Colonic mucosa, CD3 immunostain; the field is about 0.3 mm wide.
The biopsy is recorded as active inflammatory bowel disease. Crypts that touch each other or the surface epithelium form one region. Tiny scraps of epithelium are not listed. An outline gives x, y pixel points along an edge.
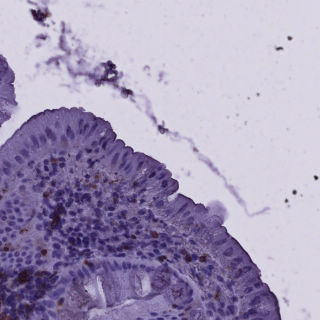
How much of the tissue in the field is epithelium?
About 50%.
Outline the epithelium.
0,147 0,272 22,277 47,268 48,248 37,229 36,196 26,174 44,156 76,150 219,262 243,298 241,319 282,319 276,298 220,216 183,194 163,165 127,146 111,124 80,109 54,109 32,118
1,54 0,54 0,130 2,125 10,119 15,110 14,75
48,293 55,319 208,319 190,286 167,266 88,261 61,275